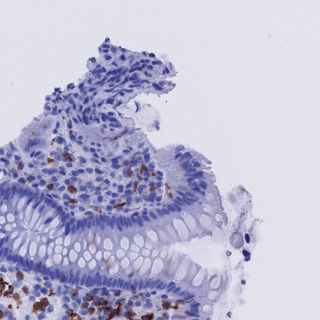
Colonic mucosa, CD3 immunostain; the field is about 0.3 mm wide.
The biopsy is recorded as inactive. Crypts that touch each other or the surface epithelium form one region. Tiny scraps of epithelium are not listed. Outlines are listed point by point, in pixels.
Epithelium:
229,217 211,162 175,144 159,153 165,200 130,215 77,217 41,191 1,183 0,258 63,284 162,292 176,304 174,319 213,319 229,281 172,247 215,236
Epithelium makes up about 40% of the tissue, in 1 region, 1 cut by the border.